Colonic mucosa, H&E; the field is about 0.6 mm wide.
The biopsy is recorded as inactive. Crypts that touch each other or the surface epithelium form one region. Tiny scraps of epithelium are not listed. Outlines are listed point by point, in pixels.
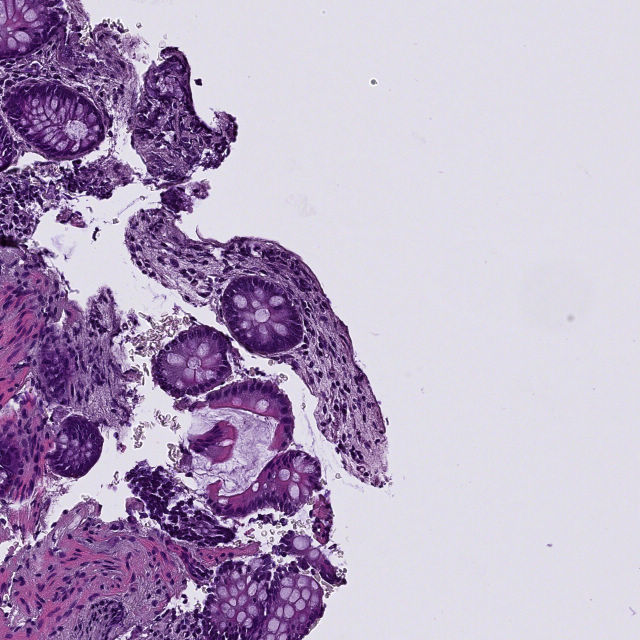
Epithelium makes up about 25% of the tissue, in 8 regions, 4 cut by the border.
Epithelium:
0,114 0,173 12,165 17,150 15,142 9,133 8,128 4,123
0,61 25,58 58,36 66,24 60,0 0,0
9,97 6,113 12,126 50,159 84,157 105,139 105,120 91,101 57,82 27,83
192,327 154,359 156,383 177,399 203,396 191,405 195,411 247,412 262,418 273,429 271,447 280,452 240,493 222,493 221,481 211,483 201,496 206,505 230,519 263,510 292,517 312,506 312,535 292,530 282,539 282,550 295,559 273,571 264,562 256,566 230,561 219,569 201,614 206,639 303,639 325,610 325,593 314,575 335,586 345,582 323,551 334,513 329,494 322,492 321,463 301,450 288,449 296,426 288,397 268,380 251,378 224,386 232,370 228,339 209,326
236,278 222,297 222,311 235,339 251,353 262,356 296,346 303,337 303,323 286,291 262,276
5,423 0,424 0,499 6,498 15,488 24,463 21,444 11,426
81,416 68,418 46,445 47,463 55,473 65,478 75,479 87,474 103,450 100,431
236,427 222,418 215,420 205,431 192,434 188,441 189,447 180,448 182,454 180,465 190,468 194,454 208,458 213,464 229,460 239,436